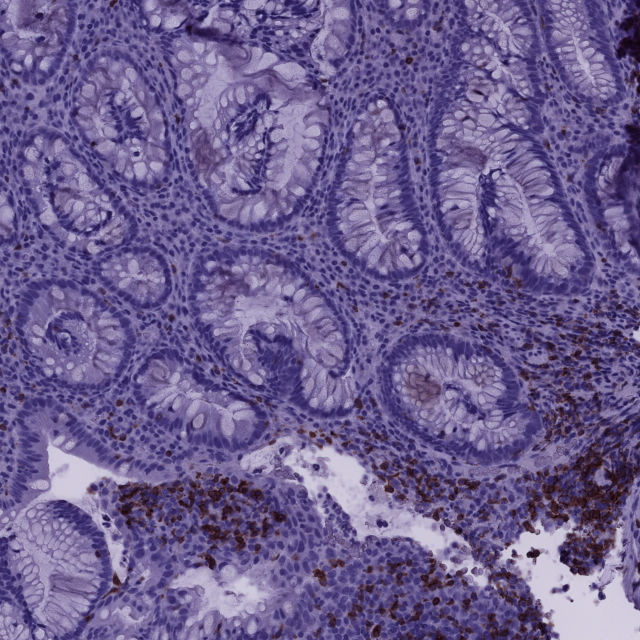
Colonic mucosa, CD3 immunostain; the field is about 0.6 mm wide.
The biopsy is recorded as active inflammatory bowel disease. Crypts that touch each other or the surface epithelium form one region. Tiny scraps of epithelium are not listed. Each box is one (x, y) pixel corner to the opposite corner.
Epithelium makes up about 55% of the tissue, in 14 regions, 8 cut by the border.
Epithelium:
(0, 0) to (79, 87)
(14, 127) to (173, 310)
(69, 48) to (175, 192)
(124, 0) to (430, 282)
(373, 0) to (432, 31)
(427, 0) to (595, 296)
(537, 0) to (626, 111)
(0, 176) to (20, 249)
(188, 245) to (366, 419)
(574, 130) to (639, 275)
(14, 277) to (137, 394)
(132, 347) to (269, 454)
(380, 333) to (542, 467)
(0, 396) to (326, 639)